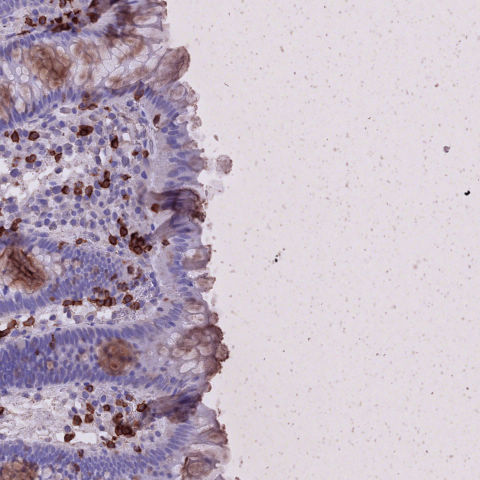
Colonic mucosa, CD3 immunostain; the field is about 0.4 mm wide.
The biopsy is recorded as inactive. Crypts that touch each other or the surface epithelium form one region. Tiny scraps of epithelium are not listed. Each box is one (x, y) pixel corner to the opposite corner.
Epithelium:
(0, 0) to (229, 479)
(0, 0) to (55, 20)
(0, 233) to (126, 319)
Epithelium makes up about 55% of the tissue, in 3 regions, 3 cut by the border.